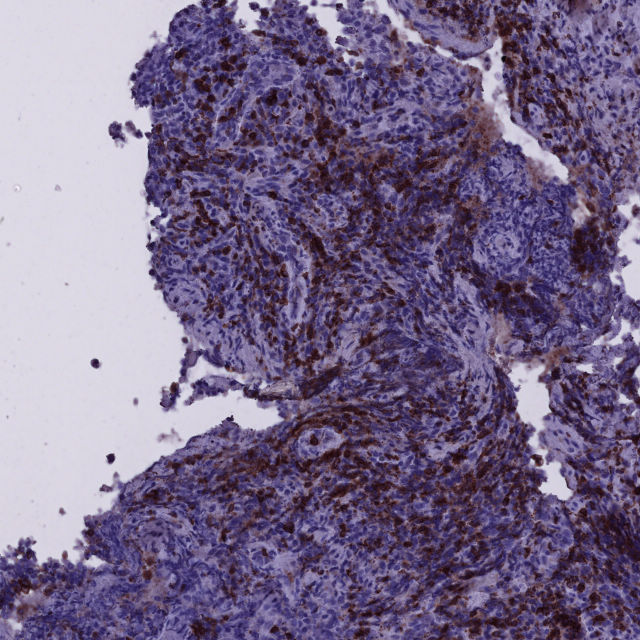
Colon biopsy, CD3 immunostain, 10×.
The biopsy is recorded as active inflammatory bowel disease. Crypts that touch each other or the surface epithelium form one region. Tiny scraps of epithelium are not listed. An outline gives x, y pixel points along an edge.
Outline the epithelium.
There is no epithelium in this field.